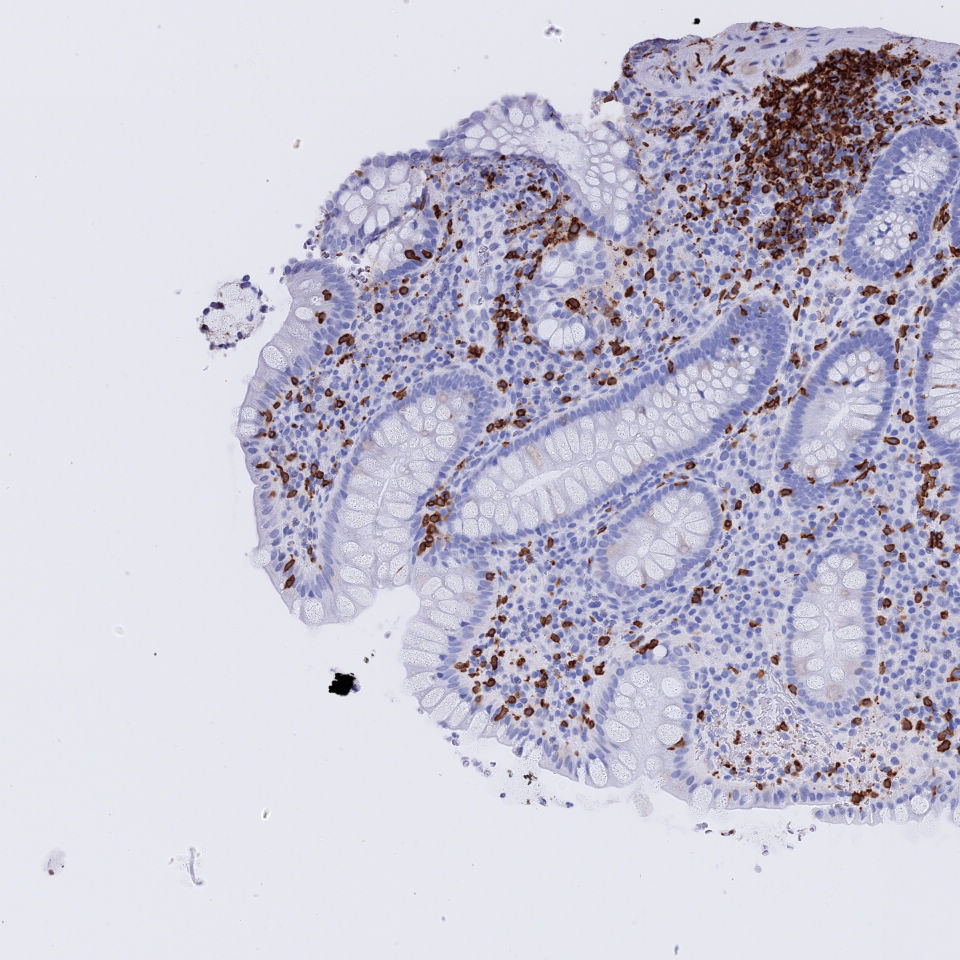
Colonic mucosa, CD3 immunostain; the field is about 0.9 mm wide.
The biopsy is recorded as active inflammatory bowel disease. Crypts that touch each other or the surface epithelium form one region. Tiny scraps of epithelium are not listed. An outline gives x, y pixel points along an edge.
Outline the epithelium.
507,95 427,143 450,160 521,159 544,165 557,177 561,198 580,232 534,259 521,298 536,343 563,358 582,360 599,350 600,336 586,312 567,299 611,281 610,248 629,245 644,233 660,193 645,175 640,146 630,131 610,119 580,131 535,93; excluding 545,124 552,125 560,134 572,136 583,149 576,164 561,162 556,153 550,155 545,149 540,148 539,142 544,137 543,126
953,136 921,127 900,136 880,159 841,244 842,259 856,278 884,284 925,254 938,206 958,176
364,160 308,233 308,246 320,256 294,259 283,269 289,311 259,354 237,416 237,438 254,485 252,554 264,559 262,569 289,612 297,601 298,618 311,629 350,622 370,606 368,598 378,589 409,586 419,608 402,639 402,664 419,713 432,714 457,741 457,731 469,729 477,739 510,746 524,760 538,750 540,768 578,782 582,768 584,783 594,788 620,788 644,775 706,810 815,806 812,816 820,821 870,826 883,822 884,809 892,821 898,808 906,810 906,822 920,822 929,813 938,818 947,807 948,820 959,827 959,786 935,772 864,803 853,803 844,790 807,781 749,785 710,775 694,757 699,685 693,659 668,639 654,639 615,664 595,698 591,742 581,748 535,730 504,704 487,699 466,676 467,652 497,604 493,559 499,550 583,522 648,478 705,454 759,407 791,342 790,316 771,297 746,298 665,363 504,443 463,482 442,535 419,556 427,502 504,405 496,386 477,372 461,368 431,375 387,404 360,434 322,522 318,561 304,566 288,550 266,441 279,404 357,318 356,288 336,260 366,256 374,276 392,284 424,268 440,244 441,216 424,162 401,151; excluding 563,472 560,477 551,481 548,481 543,484 540,484 539,485 541,487 540,490 536,487 526,494 516,495 514,493 515,490 518,487 521,486 528,480 533,479 536,476 539,476 541,474 549,472 552,470 559,470
959,185 952,199 951,214 948,217 948,233 956,253 959,255
884,330 852,333 793,400 777,453 781,494 793,506 828,501 867,468 898,386 896,346
959,275 940,293 926,322 914,390 917,426 948,471 939,494 945,532 959,542
709,487 696,481 672,483 620,516 599,536 595,577 628,601 663,592 687,578 710,557 722,535 723,511; excluding 701,515 700,518 705,522 705,530 703,532 695,533 694,535 698,542 696,544 689,542 687,540 687,536 681,531 677,530 675,532 677,543 674,546 674,552 670,557 673,561 673,565 671,567 662,565 659,568 662,573 660,577 656,578 649,574 645,566 645,558 643,556 639,556 637,558 637,566 629,575 623,575 619,573 619,564 629,556 632,549 637,548 645,543 645,533 647,531 652,534 652,541 656,543 662,540 664,533 670,528 672,523 678,519 682,510 685,510 688,514 699,513
867,545 838,544 820,553 786,609 785,680 824,723 851,715 874,685 879,569; excluding 826,588 836,591 842,602 858,606 855,615 846,615 838,623 840,629 856,627 861,631 852,641 861,650 858,655 848,655 843,660 843,675 840,678 824,676 819,670 811,669 809,664 815,655 799,655 795,650 798,641 810,638 819,631 817,627 805,627 798,609 805,604 817,606
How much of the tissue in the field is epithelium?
About 45%.